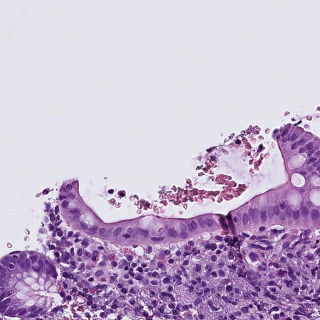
Colonic mucosa, H&E; the field is about 0.3 mm wide.
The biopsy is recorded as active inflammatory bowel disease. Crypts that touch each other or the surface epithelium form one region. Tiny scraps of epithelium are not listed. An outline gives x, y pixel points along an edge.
Epithelium makes up about 30% of the tissue, in 2 regions, 2 cut by the border.
Epithelium:
319,137 289,123 276,130 274,137 283,160 285,180 225,214 203,213 193,217 148,214 108,222 84,199 76,179 66,181 61,187 62,212 77,230 130,247 166,245 200,235 232,234 258,227 319,229
5,256 0,261 1,314 14,319 49,319 64,310 68,289 49,258 35,251